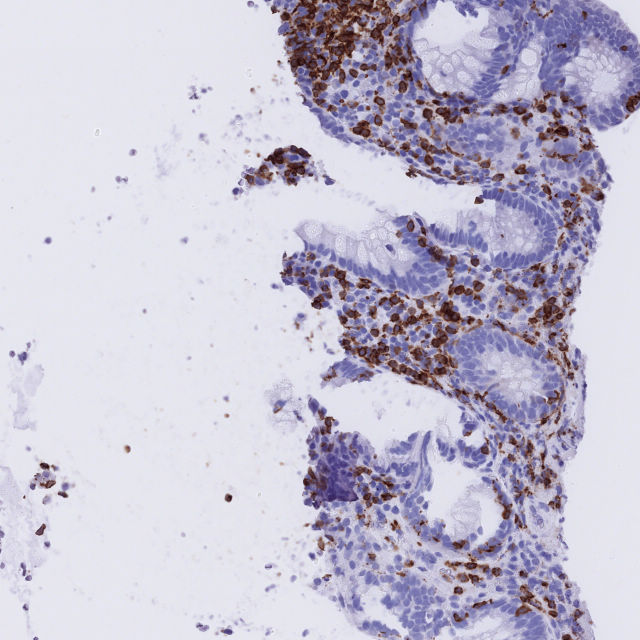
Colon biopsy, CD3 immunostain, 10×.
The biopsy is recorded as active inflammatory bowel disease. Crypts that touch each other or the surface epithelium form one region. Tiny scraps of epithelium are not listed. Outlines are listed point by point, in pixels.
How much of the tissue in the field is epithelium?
About 40%.
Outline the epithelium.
298,68 296,70 296,85 301,101 308,111 315,117 322,132 330,138 335,139 345,147 354,145 365,152 369,152 375,158 380,157 382,155 380,148 373,143 350,133 341,123 330,116 322,108 312,95 311,75 305,68
411,10 404,50 419,90 437,102 484,110 557,99 599,133 639,110 639,38 599,0 553,0 545,14 522,0 422,0; excluding 419,32 425,27 439,3 450,2 463,18 477,19 481,10 487,14 485,25 477,31 480,45 464,41 460,48 452,52 444,52 441,46 431,45 425,37 419,35
509,130 500,119 464,120 450,127 447,141 456,152 471,159 493,158 508,151
559,228 537,203 495,187 484,190 471,208 460,210 453,225 381,209 382,222 361,237 341,236 324,223 312,234 308,220 294,234 308,256 391,291 427,297 449,284 452,266 444,247 476,252 500,270 525,270 554,253
540,159 540,165 556,175 579,181 596,179 594,159 590,153 571,141 559,142 546,150
321,381 324,386 335,389 349,383 371,382 377,372 357,361 344,358 331,364 321,375
454,341 455,368 490,411 518,424 537,424 562,409 565,375 542,346 489,326 472,327
351,434 362,468 385,477 417,480 401,501 401,516 420,542 476,561 493,560 500,554 513,530 515,511 502,483 490,473 483,473 457,500 450,511 453,523 449,532 444,519 430,519 427,514 431,502 424,493 433,488 430,463 433,454 449,464 458,462 468,470 476,470 488,462 492,453 485,429 466,407 458,408 461,435 455,439 439,430 418,430 405,439 395,439 378,453 362,435; excluding 476,495 480,495 491,500 496,509 496,513 500,516 495,531 481,543 478,542 479,537 483,534 480,502 474,497
343,596 356,628 374,639 436,639 444,629 451,639 550,639 544,616 519,598 481,599 447,614 442,593 409,572 363,573; excluding 362,599 365,596 369,596 371,604 379,602 386,611 397,617 397,620 402,627 408,631 408,634 402,637 397,630 391,629 385,623 379,620 372,620 367,617 365,614 365,606 367,603